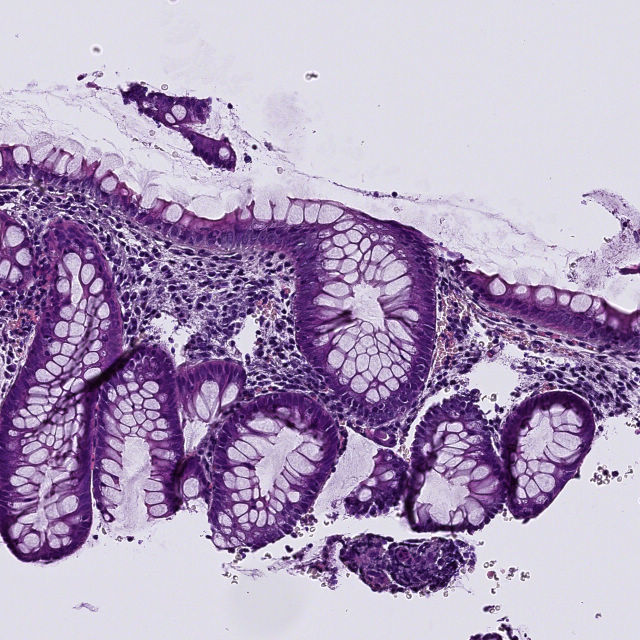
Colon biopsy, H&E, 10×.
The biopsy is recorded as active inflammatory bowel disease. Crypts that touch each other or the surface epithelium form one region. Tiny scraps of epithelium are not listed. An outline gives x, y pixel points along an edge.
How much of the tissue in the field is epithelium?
About 55%.
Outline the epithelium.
124,92 126,102 132,101 142,114 177,132 190,144 193,154 207,164 224,170 236,166 237,155 226,139 216,139 196,129 209,116 211,108 207,100 169,96 139,84
0,209 0,288 21,290 36,278 49,287 0,408 0,532 11,552 29,564 55,562 87,539 94,502 111,518 122,481 110,466 123,467 128,438 148,446 160,497 146,504 152,518 209,499 211,525 231,545 259,549 289,535 336,465 332,418 301,393 246,404 247,373 225,360 177,366 146,344 124,353 118,295 93,236 60,221 37,245; excluding 296,433 301,441 294,451 306,463 308,469 306,471 295,468 284,469 278,479 271,481 270,489 264,493 257,475 257,466 263,455 252,441 259,440 270,443 273,438 284,430; excluding 232,394 234,400 240,401 241,403 226,421 219,434 215,446 212,481 209,482 205,470 198,459 186,454 186,442 182,423 201,416 199,412 200,403 208,405 211,401 214,401 219,413 226,411 229,406 225,403 225,400
0,146 0,183 34,180 87,191 196,249 283,253 293,265 300,350 356,417 387,423 422,390 437,338 438,260 417,229 328,200 317,203 340,212 331,222 292,222 273,203 262,218 250,205 211,219 160,197 147,204 111,167 85,158 73,167 74,154 60,147 38,159 28,145; excluding 359,284 368,284 380,290 379,305 383,313 383,335 388,341 385,355 389,363 382,365 380,371 368,379 357,369 351,374 346,372 346,364 351,359 352,353 342,347 342,339 358,325 354,311 347,305 347,301 354,296 355,287
454,262 457,276 474,295 505,314 596,344 639,353 639,310 625,312 596,295 550,284 510,282 499,274 472,269 464,258
592,412 570,392 528,399 504,424 499,459 482,410 472,398 455,395 421,419 410,464 383,433 371,437 378,446 373,469 345,506 354,516 374,517 402,504 411,529 431,534 481,530 505,509 519,519 536,517 589,453 596,432; excluding 430,473 436,473 448,481 464,480 467,490 465,499 451,509 445,518 440,518 433,512 431,503 420,500; excluding 524,440 543,421 547,421 555,435 572,437 575,440 575,446 566,455 557,455 548,449 540,457 530,459 527,457